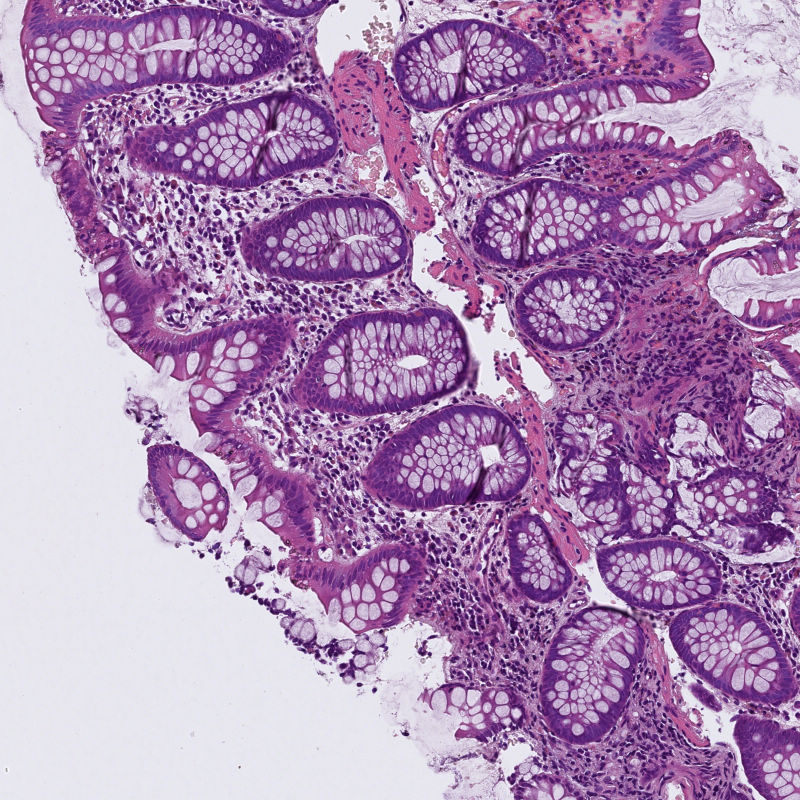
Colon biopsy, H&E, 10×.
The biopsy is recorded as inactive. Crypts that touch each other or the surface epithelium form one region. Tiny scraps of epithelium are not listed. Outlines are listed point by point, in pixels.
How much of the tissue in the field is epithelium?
About 50%.
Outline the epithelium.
28,0 20,44 39,119 49,127 40,133 41,153 71,215 78,245 98,274 107,321 155,371 171,361 169,375 188,384 190,416 208,439 206,451 228,466 233,486 254,482 244,497 247,507 257,506 259,521 289,548 289,557 276,563 265,545 245,555 225,577 226,584 246,597 255,593 260,574 287,571 294,585 311,590 354,637 330,635 321,644 315,622 288,605 289,592 264,597 266,610 294,645 323,652 341,678 355,680 375,665 385,633 405,618 425,575 418,550 385,545 353,562 321,557 327,548 317,539 307,482 276,466 268,451 234,424 242,399 283,357 292,325 271,315 188,335 162,328 158,309 172,299 177,275 163,270 145,276 135,269 127,243 101,216 87,175 87,154 80,147 79,117 92,101 164,84 249,83 283,68 295,45 278,30 202,6 170,5 116,18 67,16 56,0
340,133 332,115 311,98 276,91 216,108 183,126 138,131 125,147 130,164 149,174 236,191 325,166 336,155
261,0 269,10 297,19 319,14 331,0
393,58 400,93 428,113 532,82 547,62 534,42 479,19 440,23 404,43
702,0 657,0 648,43 674,63 671,73 595,77 491,100 459,122 457,157 493,177 516,176 559,154 675,162 667,173 616,191 550,178 506,189 476,215 471,236 481,257 523,270 601,245 645,254 710,248 761,224 786,201 734,130 677,146 656,126 604,119 630,104 669,106 708,88 715,62 699,32; excluding 741,186 742,196 737,202 738,210 735,213 718,219 704,218 686,222 681,218 687,210 694,209 725,183 737,182
411,245 388,203 340,194 254,226 241,249 248,264 269,276 329,284 387,275 405,262
799,226 789,229 776,240 716,254 705,263 703,276 707,278 724,262 744,260 763,276 793,271 799,266
466,331 452,312 436,307 353,314 311,356 290,396 304,407 357,418 426,405 468,378
611,278 588,267 541,273 516,298 513,324 537,346 554,353 589,346 614,326 621,312 618,287
749,299 738,319 749,326 771,330 763,347 799,389 799,351 786,342 799,331 799,297
147,455 148,484 174,527 192,540 202,540 212,530 224,528 232,503 210,466 179,445 158,444
534,463 526,440 505,413 460,404 419,418 391,438 362,480 375,496 394,505 431,511 513,499 527,485
525,511 515,515 506,526 510,575 522,596 548,604 568,591 574,572 549,525 541,516
560,408 552,431 558,487 584,518 583,541 601,548 596,561 607,588 635,608 677,611 671,644 715,689 746,702 789,701 796,681 764,619 735,603 713,603 722,586 715,561 682,538 657,536 675,528 748,554 789,547 791,533 770,523 783,504 768,477 728,466 703,479 671,479 667,450 643,438 630,449 620,422
753,394 744,411 745,415 750,416 758,407 770,407 779,414 779,418 764,435 757,432 749,422 744,421 740,432 746,449 754,454 775,446 799,443 799,409
617,607 594,604 575,613 545,658 542,714 553,733 570,744 597,741 618,721 650,636 645,621
435,691 436,695 442,697 446,713 455,710 461,716 455,733 459,739 482,744 503,731 514,732 526,725 528,709 525,701 509,685 487,687 449,682
691,687 692,693 705,706 716,712 721,710 722,708 714,695 703,686 695,684
741,717 734,738 751,785 765,799 799,799 799,732 766,719
513,791 514,799 585,799 566,778 541,771 521,774